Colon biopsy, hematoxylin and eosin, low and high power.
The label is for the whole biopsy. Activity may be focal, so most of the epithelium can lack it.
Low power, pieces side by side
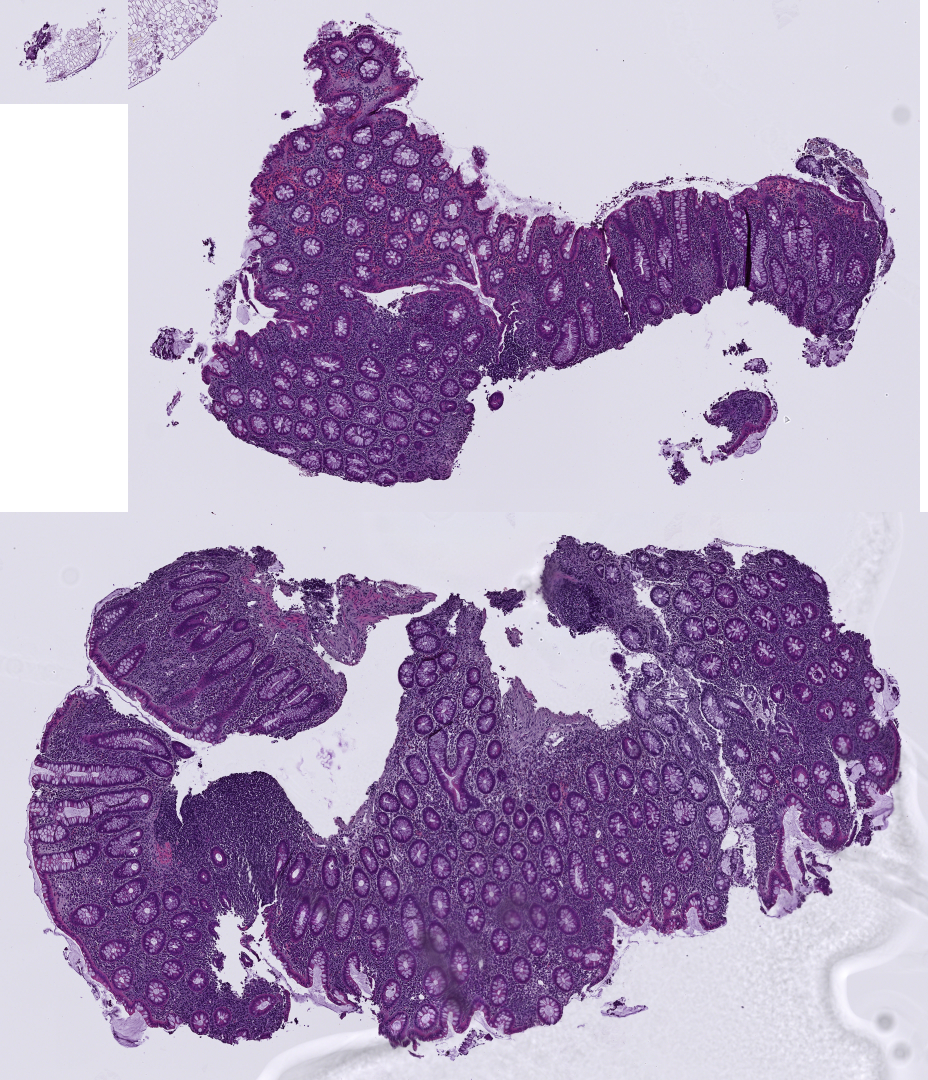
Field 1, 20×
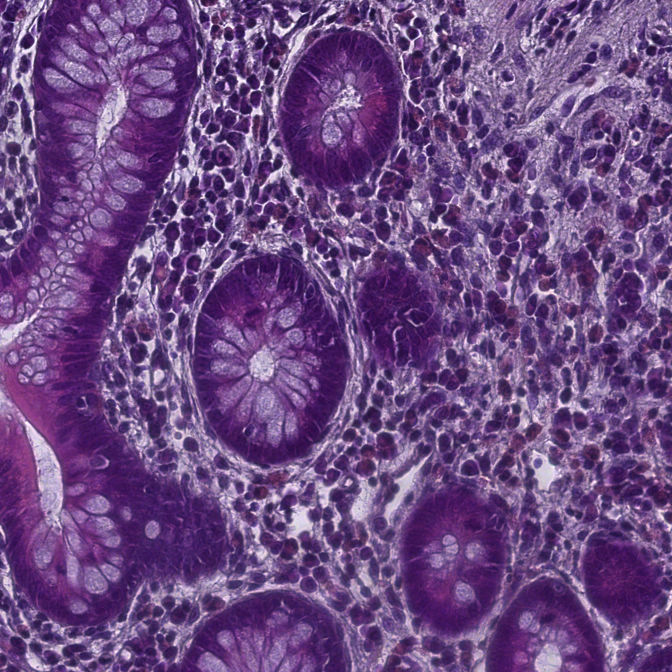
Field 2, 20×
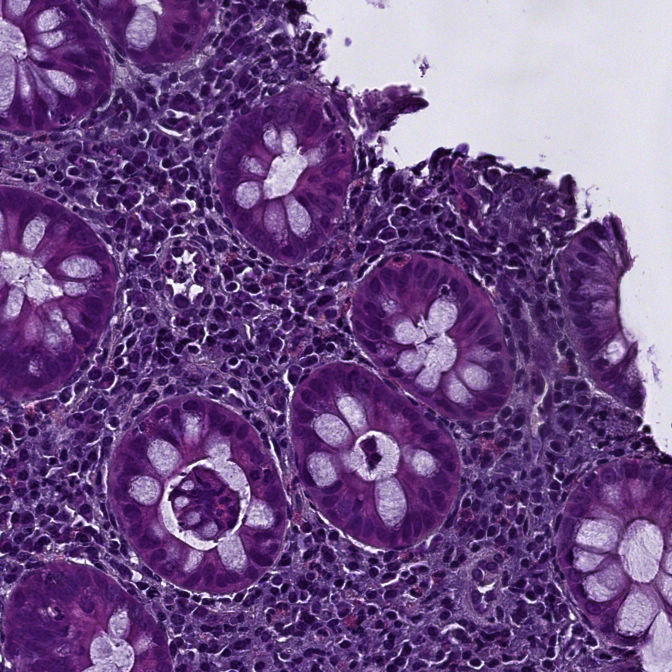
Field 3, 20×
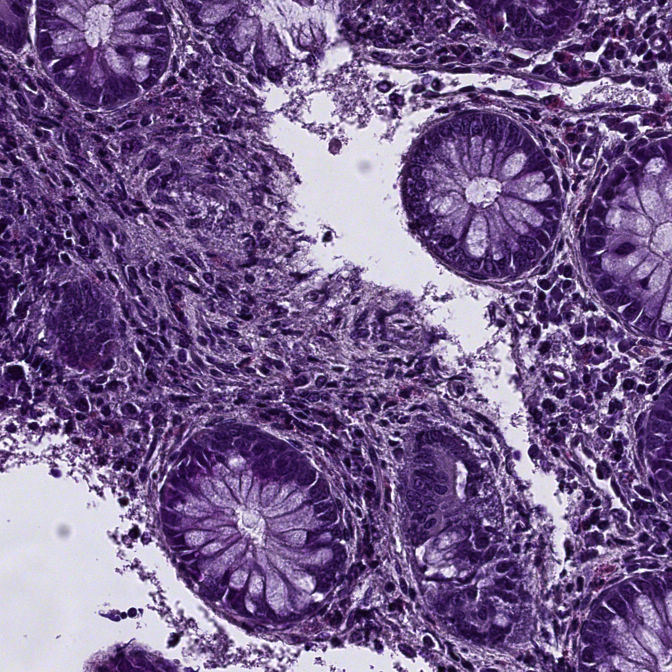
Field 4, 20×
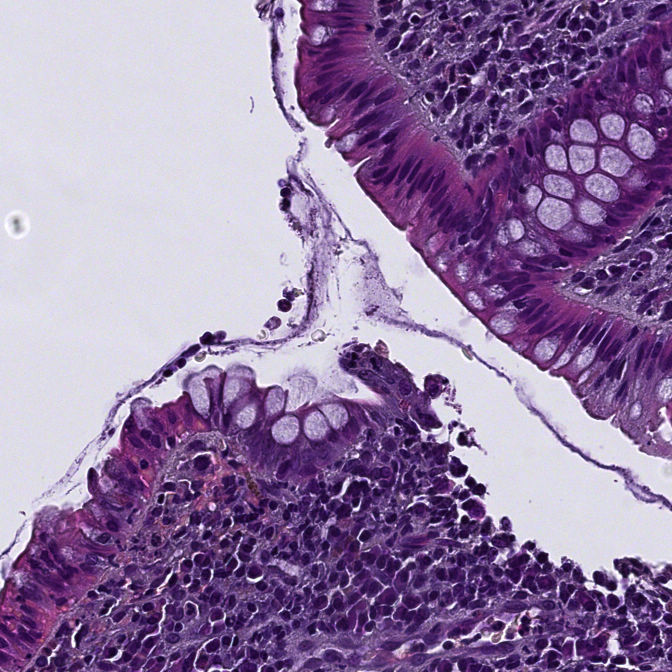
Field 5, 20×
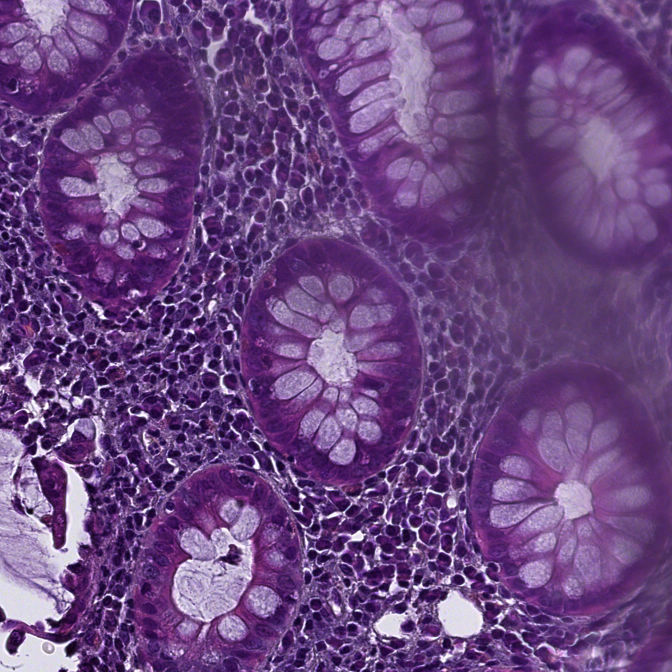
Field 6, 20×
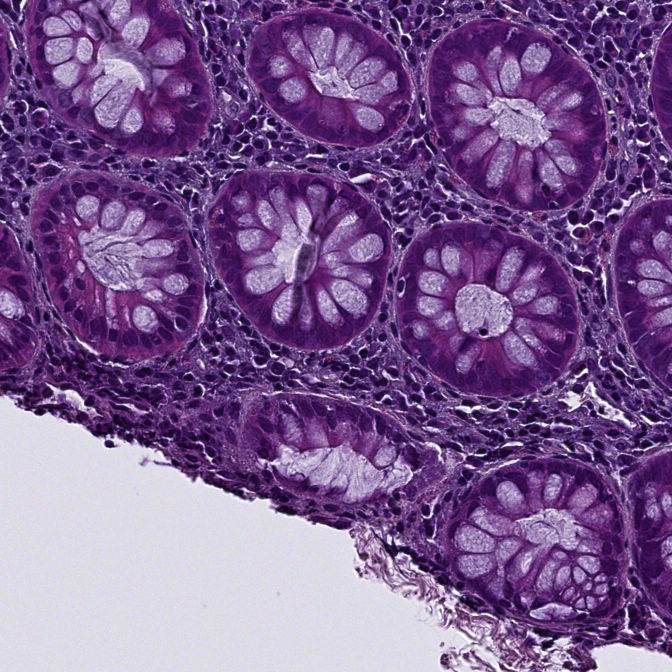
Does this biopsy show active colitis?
Inflammatory bowel disease, active.